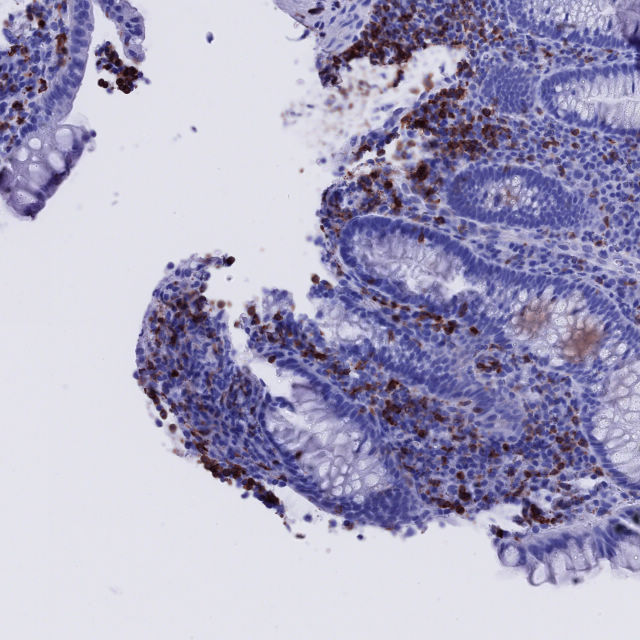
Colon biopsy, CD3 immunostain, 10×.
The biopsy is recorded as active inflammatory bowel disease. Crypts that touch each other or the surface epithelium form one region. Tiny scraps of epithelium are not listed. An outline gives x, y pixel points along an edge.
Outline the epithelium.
(129, 0) (72, 0) (70, 44) (60, 59) (59, 77) (13, 140) (0, 170) (0, 196) (21, 218) (33, 217) (43, 208) (90, 141) (86, 129) (65, 120) (85, 77) (95, 6) (115, 25) (133, 62) (141, 64) (146, 59) (145, 25)
(639, 138) (639, 118) (628, 117) (622, 104) (594, 105) (580, 99) (586, 84) (599, 87) (622, 82) (622, 95) (633, 94) (635, 83) (639, 83) (639, 61) (566, 70) (540, 81) (520, 67) (503, 64) (495, 66) (484, 82) (484, 97) (502, 113) (525, 114) (544, 108) (567, 124) (611, 136)
(507, 0) (509, 21) (538, 36) (639, 49) (639, 0)
(341, 232) (340, 254) (366, 283) (573, 377) (595, 453) (618, 485) (639, 494) (639, 330) (603, 293) (580, 280) (487, 262) (445, 234) (400, 220) (357, 219); excluding (444, 283) (450, 278) (452, 278) (455, 272) (461, 271) (463, 277) (468, 283) (472, 285) (481, 285) (485, 289) (483, 292) (468, 289) (454, 295) (451, 298) (448, 298) (447, 289) (444, 286); excluding (403, 264) (410, 266) (413, 262) (416, 262) (420, 271) (425, 275) (432, 276) (434, 280) (426, 287) (423, 282) (420, 281) (416, 286) (416, 290) (412, 291) (408, 287) (404, 277) (399, 274)
(446, 193) (453, 211) (484, 224) (580, 229) (593, 218) (586, 195) (525, 167) (469, 169)
(268, 353) (264, 360) (277, 377) (287, 373) (295, 380) (289, 397) (255, 384) (258, 422) (294, 487) (348, 519) (382, 525) (405, 519) (413, 507) (411, 482) (361, 407) (293, 357)
(308, 291) (307, 299) (320, 304) (313, 318) (301, 313) (298, 323) (312, 344) (376, 364) (445, 400) (464, 402) (489, 428) (507, 434) (520, 431) (519, 406) (484, 386) (454, 359) (421, 346) (339, 285) (325, 279)
(639, 507) (626, 508) (608, 521) (585, 529) (547, 534) (531, 541) (505, 541) (497, 548) (497, 558) (503, 567) (527, 575) (532, 586) (577, 579) (599, 568) (603, 560) (614, 570) (637, 571)
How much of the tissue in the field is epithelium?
About 35%.